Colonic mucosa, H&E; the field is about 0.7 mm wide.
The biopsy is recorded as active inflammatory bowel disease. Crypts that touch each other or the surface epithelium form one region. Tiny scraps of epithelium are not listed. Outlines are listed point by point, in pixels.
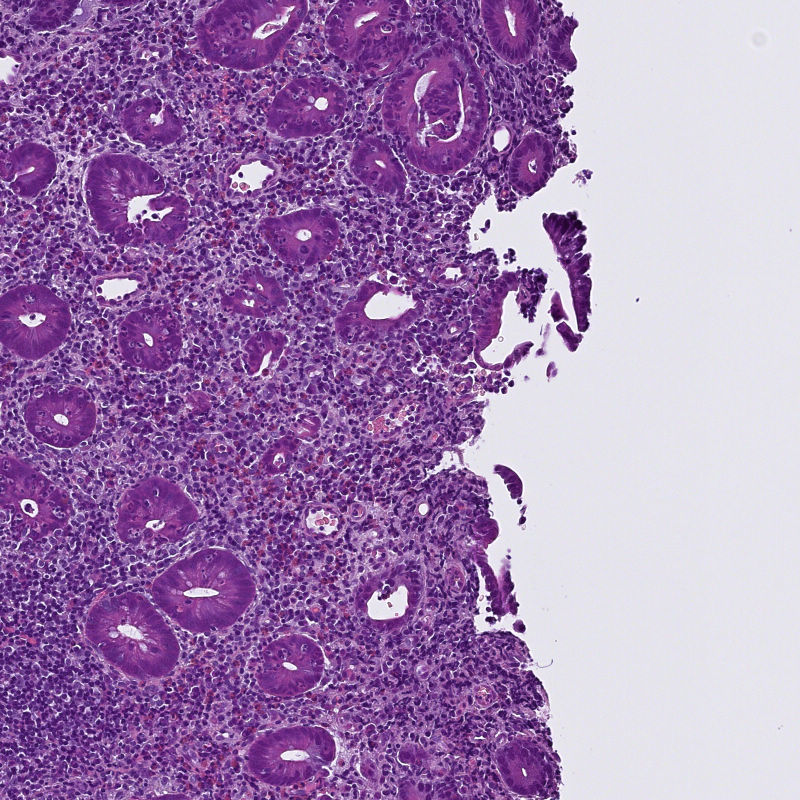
Epithelium makes up about 25% of the tissue, in 33 regions, 8 cut by the border.
Epithelium:
29,23 40,32 54,30 71,17 78,7 79,0 38,0 30,13
123,113 121,124 125,131 147,146 170,144 177,140 183,129 176,112 156,98 134,101
200,49 209,60 229,68 259,68 276,59 299,29 309,8 307,1 227,0 198,23
336,83 325,78 293,81 274,100 268,113 269,125 290,139 330,132 341,120 347,102
341,0 328,18 327,42 345,59 369,69 385,65 392,74 382,114 401,150 434,174 464,167 482,143 489,108 481,73 452,12 442,9 436,17 448,40 414,57 412,16 404,0
484,0 482,19 495,51 513,63 527,59 537,46 541,15 534,0
567,19 551,36 549,50 561,66 572,69 576,66 576,57 571,48 571,38 578,23 574,19
35,143 22,145 13,151 0,151 0,177 27,198 48,186 58,165 48,148
91,163 85,188 100,231 122,245 169,245 182,236 189,222 188,203 153,167 113,153
322,208 267,219 261,229 266,241 284,260 305,266 323,260 335,248 340,228
369,138 351,154 350,167 363,183 375,191 394,194 405,183 401,163 387,144 377,138
539,134 531,134 513,154 510,162 509,178 512,185 527,194 543,188 556,168 552,146
544,214 543,226 569,277 572,306 579,332 574,333 565,322 568,317 561,306 557,293 552,299 550,311 554,320 558,323 556,326 567,347 570,350 574,350 582,340 582,333 588,328 591,309 591,290 593,284 588,273 591,260 583,252 587,240 584,234 585,230 574,213 568,213 566,215 552,213 549,216
26,285 0,298 0,342 24,358 38,360 61,345 72,318 66,302 41,285
145,307 122,323 119,346 124,358 132,365 150,371 163,370 179,359 182,330 169,307
222,297 225,309 248,317 271,315 286,303 277,280 258,267 241,274 233,288
280,333 262,330 249,337 245,345 245,353 248,364 246,369 250,374 254,374 259,369 266,354 270,354 272,362 279,358 285,345 284,337
421,298 415,293 412,296 413,307 406,309 397,316 379,319 369,318 364,311 367,302 378,292 387,295 390,288 380,282 366,281 345,302 335,320 335,330 340,339 347,344 361,345 376,341 399,325 408,323 424,310
510,270 506,270 498,278 480,286 469,316 475,332 474,358 482,367 496,371 508,368 523,360 533,344 530,341 517,344 503,363 492,365 484,361 480,355 480,352 499,332 503,300 510,290 516,291 518,289 517,276
0,459 0,501 32,502 35,505 36,512 31,517 31,536 34,539 47,535 68,521 71,514 70,504 51,481 17,458
84,391 77,387 47,390 25,409 29,431 38,441 59,448 71,448 84,441 93,431 97,418
190,499 172,483 159,478 144,481 121,502 119,536 132,546 151,539 179,540 196,519 197,511
319,416 310,413 297,417 291,423 286,435 263,454 259,461 261,469 273,476 286,472 293,463 299,444 313,439 319,433 321,428
496,463 494,465 494,472 504,481 510,494 514,498 518,498 523,491 518,475 507,466
99,602 86,623 86,634 93,647 130,676 155,679 167,675 177,663 180,648 149,601 126,593
227,551 205,549 173,566 153,586 158,607 193,632 232,625 252,602 256,588 248,569
305,636 284,637 265,650 258,681 266,691 290,697 310,689 320,680 325,665 323,654
410,564 396,564 388,570 370,576 363,582 356,593 355,608 358,615 362,617 369,615 368,602 375,592 383,601 403,586 406,589 406,605 403,613 396,614 382,623 387,629 395,629 405,624 416,612 424,586 421,575
335,741 321,728 308,726 268,732 252,747 248,765 265,783 280,787 300,784 330,765 336,754
362,757 357,764 359,772 370,783 376,783 380,775 377,765 371,760
399,749 399,759 403,766 426,770 433,767 436,762 436,758 430,752 415,742 404,744
520,738 498,753 497,764 507,786 515,793 530,797 546,787 554,770 545,751 535,741
399,783 401,799 466,799 455,785 434,778 404,778